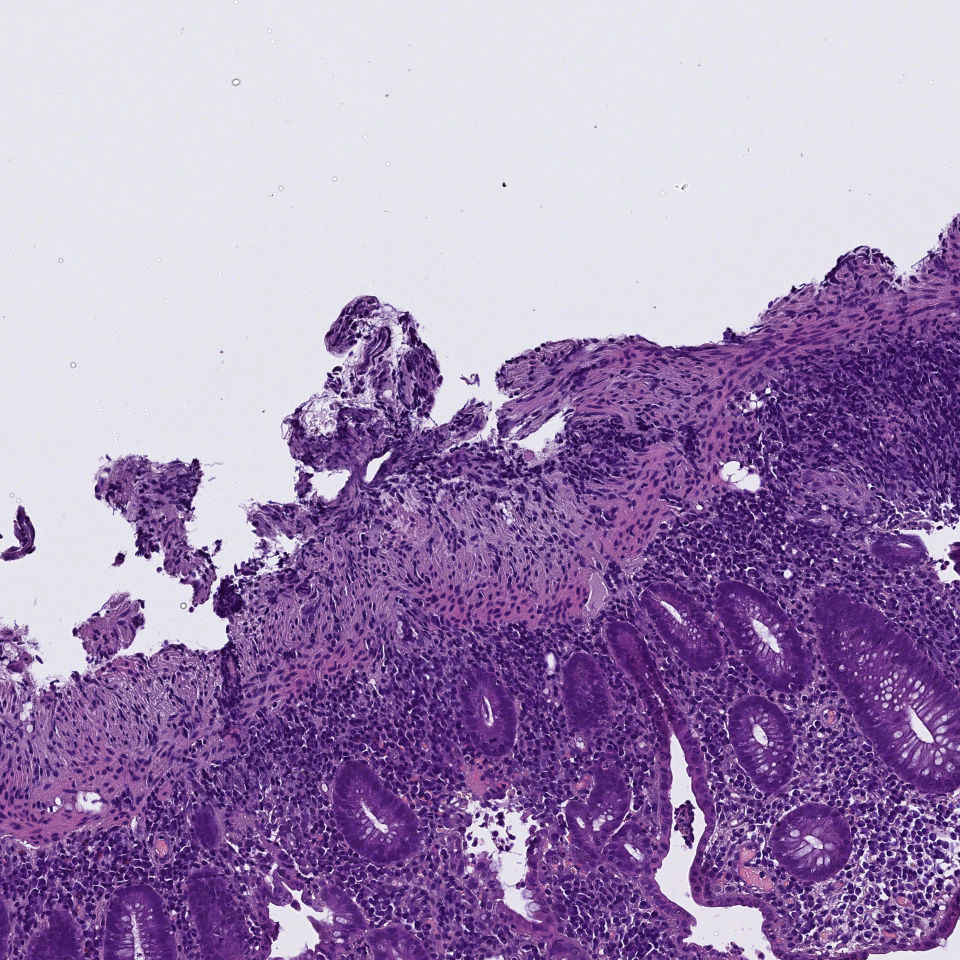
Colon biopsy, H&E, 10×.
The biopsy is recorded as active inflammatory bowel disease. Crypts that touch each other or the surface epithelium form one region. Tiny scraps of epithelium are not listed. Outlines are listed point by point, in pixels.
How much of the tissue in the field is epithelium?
About 20%.
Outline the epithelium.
609,626 607,639 612,651 642,694 661,742 661,750 657,758 656,792 660,811 661,836 654,839 645,827 636,822 624,825 622,823 631,802 627,786 616,770 600,770 595,778 595,786 588,801 573,802 566,810 570,852 578,864 585,867 595,864 613,865 635,877 654,905 688,934 691,927 697,924 696,919 689,912 672,901 662,891 656,879 656,874 669,850 673,808 670,792 674,778 671,767 671,738 674,736 683,752 691,790 705,824 705,830 699,840 689,873 691,892 695,901 709,908 727,909 740,906 756,909 762,918 761,930 775,956 780,959 867,959 870,955 884,955 900,951 924,952 942,946 953,933 959,920 959,888 946,904 944,914 928,936 882,947 874,946 837,956 821,957 784,949 777,940 779,929 777,918 762,901 740,894 724,894 707,898 703,885 704,854 717,822 714,798 708,787 704,758 699,743 688,726 684,714 672,701 662,683 656,663 640,632 626,622 614,622
649,586 643,592 641,605 663,638 693,668 703,672 715,666 723,650 700,605 669,583
721,585 716,611 748,667 778,691 793,694 803,690 813,673 811,660 784,612 765,594 742,582
824,591 813,605 819,647 857,723 906,781 928,794 959,788 958,692 879,612
873,547 876,557 891,567 913,566 927,555 927,549 920,538 909,534 882,534
347,763 334,783 332,805 346,841 382,865 416,853 421,837 412,810 367,766 357,761
479,668 469,671 460,686 462,719 474,746 482,754 497,758 513,746 517,713 494,675
577,655 564,668 562,694 572,727 583,733 605,725 612,705 602,672 591,658
752,696 739,701 732,709 729,733 743,767 761,789 772,793 780,790 792,776 796,760 793,732 779,707 760,696
121,887 108,904 104,959 178,959 159,895 144,883
191,878 187,894 203,959 337,959 364,925 345,891 304,880 291,858 266,836 260,841 278,866 271,885 261,876 252,881 259,943 220,876 206,868; excluding 327,912 324,919 313,917 310,920 319,940 312,948 306,947 299,954 287,958 271,955 272,945 280,934 280,924 270,916 271,904 286,906 293,901 293,893 299,892 306,906 319,913
200,807 192,817 192,824 196,838 205,849 208,849 217,844 220,831 215,823 212,809
478,854 472,875 483,886 493,913 501,922 526,937 542,940 547,946 545,959 590,959 581,947 566,940 558,932 556,915 547,902 542,885 543,854 560,828 554,819 547,819 529,829 530,837 525,843 529,872 521,885 526,902 524,915 505,904 504,889 493,867 491,855 485,851
807,804 776,826 771,847 774,857 791,874 819,882 842,868 849,859 853,843 850,830 837,811 822,804
0,899 0,959 4,959 11,924 8,910
75,922 61,912 54,914 31,941 24,959 80,959 81,944
369,938 373,959 431,959 420,941 399,926 378,930